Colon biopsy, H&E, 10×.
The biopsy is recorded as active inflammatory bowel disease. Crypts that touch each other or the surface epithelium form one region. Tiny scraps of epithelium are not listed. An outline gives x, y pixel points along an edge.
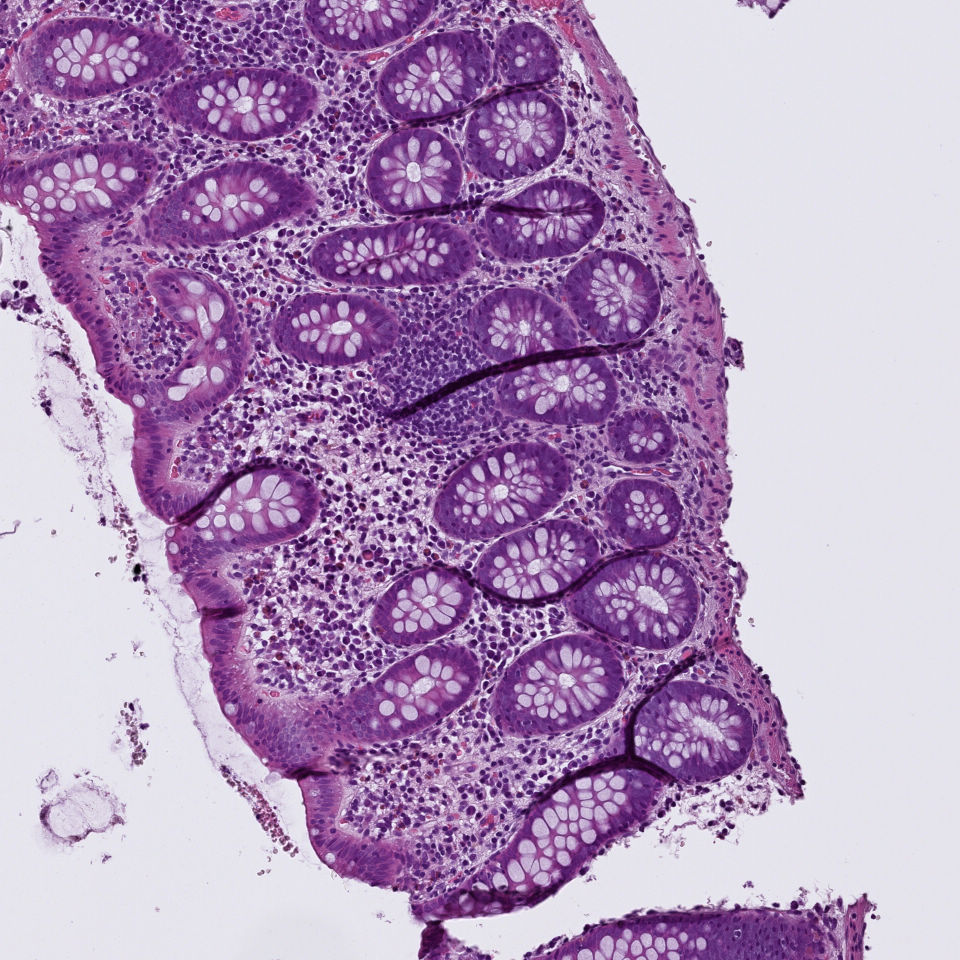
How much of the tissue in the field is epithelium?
About 45%.
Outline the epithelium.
17,72 31,90 68,101 91,100 176,68 182,49 161,33 109,19 61,19 29,42
319,90 288,72 221,70 177,84 164,105 173,121 231,142 290,133 310,119
304,15 325,45 364,51 413,32 430,16 434,0 309,0
567,136 563,110 536,90 558,74 560,56 550,36 532,23 510,26 499,38 495,56 508,84 491,96 480,95 491,72 488,50 477,36 464,31 422,39 394,59 380,77 379,100 399,120 442,123 471,111 466,128 469,158 479,172 496,180 518,179 551,165
738,5 741,7 747,7 750,9 759,6 761,10 771,20 777,15 780,10 783,9 787,3 794,0 736,0
0,142 0,202 14,207 36,231 40,268 52,294 85,332 106,390 132,412 135,482 148,510 166,525 165,555 178,584 195,604 202,650 222,714 270,770 296,782 308,837 319,859 345,878 388,887 407,861 405,847 361,839 339,826 344,791 326,765 326,753 337,742 392,741 442,720 477,686 476,660 459,646 429,647 397,663 337,707 270,701 255,690 242,646 247,610 224,577 224,567 238,553 305,531 317,516 320,497 309,480 267,459 226,473 209,487 171,477 175,437 227,399 243,380 251,348 227,292 203,273 157,270 150,279 151,290 190,347 169,376 142,379 119,352 111,321 84,269 84,254 93,227 128,210 148,191 158,168 154,155 133,142 114,142 19,160
315,196 296,173 259,161 229,161 160,201 143,217 139,231 147,244 159,248 214,245 299,216 312,207
446,138 403,129 374,151 367,169 370,195 389,213 412,219 348,226 322,237 311,255 318,274 341,284 391,288 446,284 473,267 477,251 464,233 419,218 447,211 461,187 462,166
603,202 577,181 550,178 491,206 484,218 486,236 497,254 513,262 565,256 596,236 606,215
602,250 571,270 564,296 591,335 609,344 623,344 637,339 653,325 661,292 655,276 638,259 619,251
272,329 285,352 327,367 346,367 387,352 399,327 389,310 369,298 309,293 285,307
477,305 474,335 504,370 501,408 522,420 558,426 595,425 611,414 619,395 616,380 600,358 578,344 571,320 551,299 514,287 497,290
439,494 433,517 446,534 477,541 517,531 493,545 477,567 481,589 500,604 535,608 567,597 577,620 609,639 654,651 678,646 692,633 701,603 684,564 659,551 676,539 684,520 669,487 648,479 613,487 604,517 634,549 606,561 577,523 550,520 520,530 557,505 572,479 564,457 545,444 514,443 476,456
608,427 608,442 615,456 635,465 662,461 677,441 663,415 646,408 625,412
465,573 444,564 425,565 408,573 374,609 376,632 386,642 407,647 453,631 467,619 472,606 472,587
613,649 583,634 570,634 527,651 495,692 496,724 518,737 550,736 606,713 625,681
749,711 695,681 645,699 602,754 532,803 501,854 460,888 413,909 424,926 420,956 452,959 447,920 507,914 554,895 603,845 643,822 669,783 706,783 740,769 757,730
825,940 813,921 776,913 656,913 602,926 534,959 812,959